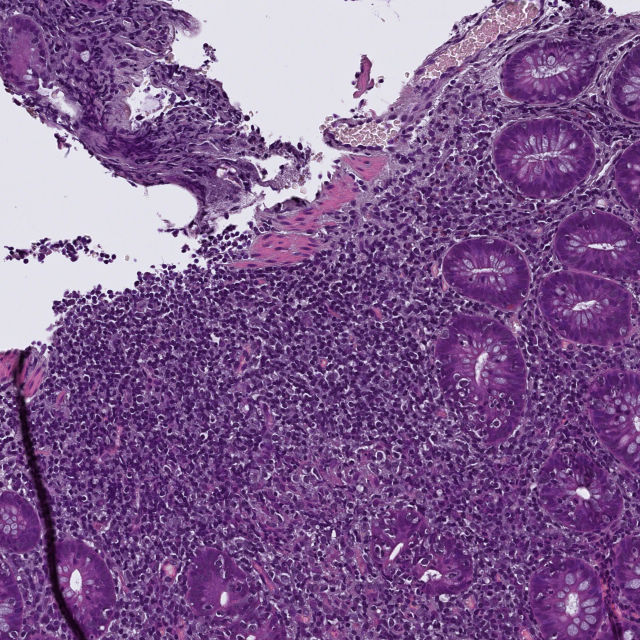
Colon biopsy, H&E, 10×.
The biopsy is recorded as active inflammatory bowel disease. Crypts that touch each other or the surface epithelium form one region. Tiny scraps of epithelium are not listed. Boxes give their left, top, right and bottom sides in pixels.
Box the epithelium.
left=0, top=16, right=48, bottom=94
left=493, top=119, right=595, bottom=198
left=502, top=36, right=602, bottom=105
left=611, top=45, right=639, bottom=122
left=443, top=238, right=530, bottom=310
left=539, top=210, right=639, bottom=345
left=615, top=142, right=639, bottom=210
left=435, top=315, right=527, bottom=446
left=589, top=371, right=639, bottom=474
left=0, top=492, right=42, bottom=553
left=368, top=507, right=476, bottom=597
left=538, top=451, right=623, bottom=532
left=0, top=556, right=24, bottom=639
left=46, top=540, right=116, bottom=633
left=188, top=549, right=289, bottom=639
left=530, top=559, right=639, bottom=639
left=615, top=536, right=639, bottom=615
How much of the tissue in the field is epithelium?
About 20%.